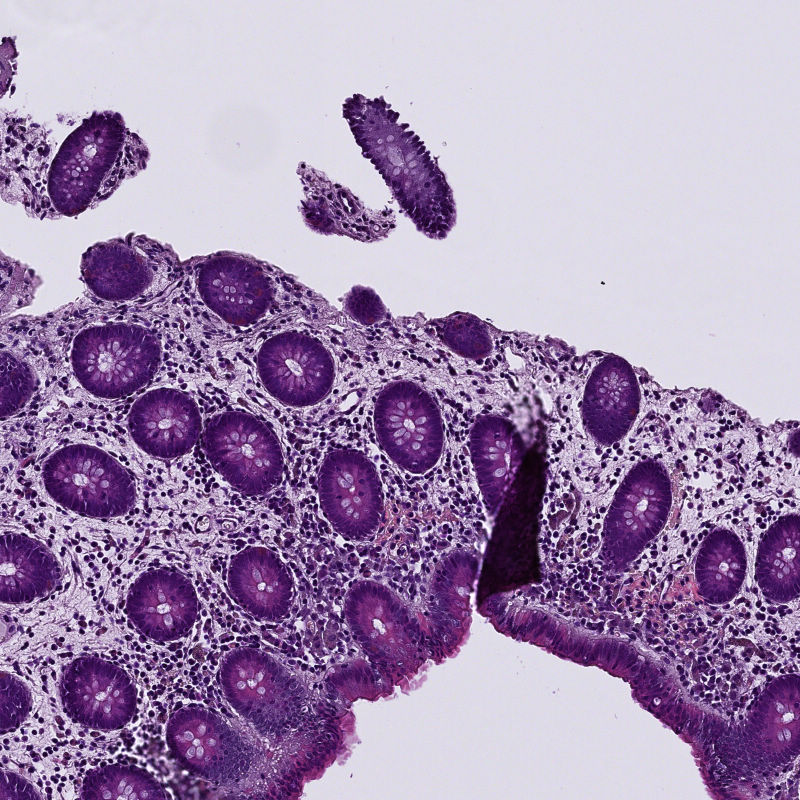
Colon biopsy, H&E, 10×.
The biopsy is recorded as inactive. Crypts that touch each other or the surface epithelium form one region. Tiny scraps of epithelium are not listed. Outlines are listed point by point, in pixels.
Epithelium:
118,115 97,114 61,146 48,174 48,192 61,213 82,212 99,190 125,140
352,100 345,116 364,156 420,230 445,235 456,212 447,207 447,181 423,142 384,102
84,264 84,278 89,288 99,297 111,302 136,297 147,289 153,279 151,268 144,259 130,249 112,242 99,244
208,261 198,274 198,288 208,307 235,325 256,322 267,312 274,289 269,277 255,264 228,251
8,351 0,351 0,419 22,407 35,387 30,367
148,330 125,323 84,330 71,354 79,382 100,398 120,398 142,387 154,376 162,354
264,344 257,357 257,370 275,398 287,405 306,407 327,396 335,378 335,365 317,339 301,332 286,332
357,287 347,298 346,308 352,317 365,324 378,321 385,311 382,301 372,290
390,384 380,394 374,411 375,429 390,458 400,467 419,474 440,458 445,430 431,395 411,381
438,328 441,340 461,356 479,359 491,350 492,341 487,326 473,315 449,317
616,355 606,357 593,370 581,403 585,429 605,445 627,435 641,408 642,396 634,370
45,464 43,480 47,492 58,504 94,519 114,518 125,514 135,503 137,494 130,476 96,447 71,445 56,452
159,389 135,404 129,430 142,450 159,459 171,459 191,449 202,419 194,401 184,393
217,417 206,430 204,442 216,470 246,494 261,495 280,482 284,455 275,433 251,414 241,411
337,451 324,461 319,473 322,508 335,529 362,540 376,531 385,516 383,487 365,456 354,450
489,415 477,421 470,433 469,446 486,508 496,518 506,499 515,493 514,483 527,449 514,424 501,416
653,460 640,462 625,477 604,522 602,555 619,571 659,534 669,517 673,485 664,467
9,532 0,536 0,601 21,605 50,591 62,572 59,562 41,542
159,569 136,581 127,598 127,614 146,636 170,641 184,636 193,626 199,602 192,584 180,572
480,561 465,551 443,559 432,576 425,612 378,583 356,585 344,612 367,658 339,666 316,701 299,677 253,648 230,653 220,668 226,698 261,736 275,744 285,742 282,754 240,736 202,708 184,709 171,719 166,730 169,754 183,769 221,783 222,799 300,799 305,786 347,750 356,727 357,701 385,698 397,688 405,691 427,662 459,650 471,627 470,594 483,573
245,550 230,565 228,580 233,597 258,618 270,622 282,618 294,599 290,574 270,550
478,610 508,637 626,682 634,699 691,747 713,799 758,799 799,755 799,675 778,678 744,720 729,721 690,703 664,668 625,641 592,637 525,608 509,590 493,593
724,529 714,531 704,541 695,562 699,595 717,605 730,601 741,590 748,573 742,542
797,514 783,517 769,529 756,556 756,578 764,595 781,603 799,595
0,671 0,730 18,727 27,718 33,697 20,679
78,658 68,667 59,686 59,696 69,717 95,730 112,731 124,726 136,711 138,692 130,677 116,665 97,657
81,790 82,799 166,799 158,781 147,771 133,766 109,765 93,770 86,776
0,769 0,799 42,799 34,786 25,778 12,771
Epithelium makes up about 40% of the tissue, in 28 regions, 8 cut by the border.